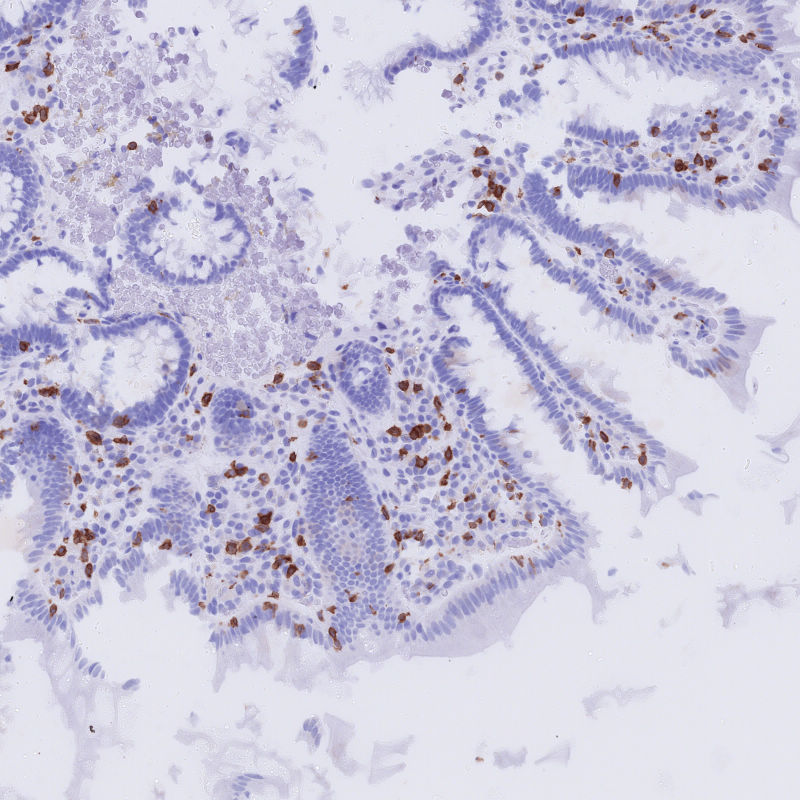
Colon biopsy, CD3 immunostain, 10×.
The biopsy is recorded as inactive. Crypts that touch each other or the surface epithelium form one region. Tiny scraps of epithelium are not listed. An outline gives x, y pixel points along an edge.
Epithelium makes up about 45% of the tissue, in 16 regions, 6 cut by the border.
Epithelium:
85,0 31,1 27,8 24,5 21,7 21,15 15,24 6,18 2,10 3,5 0,4 0,47 51,26 72,10 80,7
306,5 300,5 295,13 284,21 284,24 291,29 289,35 294,49 278,51 270,58 277,76 293,91 299,91 314,66 317,29
503,0 464,0 464,9 473,6 474,11 469,16 477,20 463,33 464,40 459,39 455,46 450,43 442,46 428,36 408,45 381,70 382,81 393,85 397,75 408,68 428,71 436,63 459,64 477,55 501,29
544,90 540,85 532,82 525,84 520,93 509,87 502,91 498,103 501,108 509,108 519,116 534,113 540,107 541,99 545,95
527,0 553,17 595,19 612,26 631,26 636,21 663,24 706,9 729,10 745,24 747,32 740,44 711,52 635,36 588,38 553,50 557,59 567,62 570,76 579,58 601,79 605,74 598,65 600,56 609,63 614,54 615,63 623,64 626,78 639,77 635,63 641,58 647,72 658,76 662,71 668,81 686,76 717,85 717,91 706,95 696,108 688,102 658,105 647,120 646,131 654,139 685,146 707,143 727,131 743,133 755,119 753,111 743,108 750,89 756,99 766,97 771,104 774,88 791,98 768,118 763,157 746,184 725,187 670,173 622,173 568,162 566,186 574,197 596,192 604,204 644,202 646,193 660,192 670,196 668,214 681,221 691,205 717,214 733,213 736,208 756,213 771,209 795,221 790,201 799,178 799,147 793,149 789,144 799,138 799,67 792,62 799,58 796,25 784,16 799,0 638,0 634,11 622,0
565,125 569,135 606,148 631,149 638,146 642,140 641,135 634,129 625,130 607,122 598,125 595,122 596,108 589,105 581,113 575,113
4,262 5,280 22,264 41,267 47,257 73,276 85,272 94,290 67,288 45,320 26,315 14,323 0,315 0,364 35,351 58,353 71,376 56,395 64,412 87,430 138,432 165,418 194,358 190,338 172,316 115,314 123,287 111,262 96,267 56,246 25,249; excluding 71,376 77,372 75,367 76,361 81,358 81,350 88,344 90,338 94,341 102,340 117,345 124,339 132,339 135,343 139,344 139,349 135,354 137,357 143,355 146,341 150,338 154,339 155,345 162,347 157,352 160,364 156,369 162,382 152,392 151,396 139,400 122,410 115,408 108,397 106,388 108,384 107,378 113,373 109,361 115,357 115,351 110,346 105,350 101,359 101,374 97,379 97,385 93,389 83,386
0,141 0,177 6,173 11,178 5,182 9,192 5,199 7,204 0,207 0,216 10,213 15,218 9,221 8,229 0,229 0,253 10,246 39,209 44,186 39,164 29,149
119,236 125,263 146,281 167,290 201,294 217,292 247,269 254,246 245,218 233,204 215,196 202,198 208,214 195,214 202,218 200,226 209,236 203,253 187,254 182,242 156,237 154,231 165,229 172,211 187,210 179,191 142,197 126,217
658,315 641,313 611,297 591,274 552,256 526,223 506,214 483,214 477,219 466,241 466,267 456,268 433,250 422,252 409,244 403,246 402,253 413,271 423,272 431,280 456,273 466,282 439,286 429,295 433,315 450,332 432,358 432,367 501,468 517,486 553,510 555,524 549,537 536,548 491,565 473,584 439,609 420,616 410,610 400,596 386,522 353,437 335,415 322,412 309,432 302,491 308,545 325,582 325,597 316,614 303,614 274,600 265,600 240,612 243,602 239,596 215,595 184,568 172,570 161,591 170,602 180,599 187,603 189,613 201,620 225,618 212,625 208,639 215,649 218,681 223,681 223,672 228,668 239,669 242,663 251,661 251,644 261,650 268,648 268,625 276,634 286,631 292,641 307,640 326,652 341,655 338,669 344,675 349,666 360,660 377,663 395,654 405,660 415,656 457,654 470,645 468,639 459,638 464,628 481,629 482,618 491,613 522,614 547,586 559,584 564,577 576,582 583,579 589,564 589,549 598,544 596,538 601,532 589,524 587,512 572,509 573,501 565,499 553,485 556,477 534,474 526,468 528,463 540,462 534,451 514,441 520,433 514,422 496,429 491,427 492,420 484,417 493,409 485,403 488,396 485,388 474,395 470,392 474,379 466,373 472,364 466,350 472,342 460,333 457,315 450,306 454,300 468,296 470,316 479,315 484,325 493,326 496,346 514,357 525,393 537,399 532,409 542,412 542,420 552,425 564,450 573,452 575,443 579,444 591,474 614,481 628,492 636,486 640,509 646,515 654,504 674,493 676,480 686,474 685,458 656,439 643,422 620,406 628,402 626,394 607,383 597,394 586,381 584,367 561,358 566,347 556,344 552,338 542,338 545,328 536,322 537,314 521,317 508,306 507,297 513,286 503,284 502,277 511,268 500,259 500,253 509,236 530,243 531,266 540,266 552,281 567,285 570,291 584,297 581,312 584,315 591,310 597,312 597,329 603,324 609,329 616,323 617,339 628,337 647,343 657,334; excluding 533,355 542,361 574,397 581,400 598,416 612,423 636,441 638,452 631,456 631,463 608,464 591,440 578,435 561,403 546,383 544,375 538,369 532,358
225,132 220,138 222,145 239,157 247,157 253,145 250,135 240,129 233,129
524,176 523,198 541,228 574,246 628,264 670,295 700,304 718,319 718,340 709,349 702,350 698,357 675,343 669,345 675,365 692,376 711,378 730,391 745,384 751,356 763,334 757,319 733,305 725,306 728,296 724,292 700,286 697,278 678,266 686,262 677,256 665,263 642,248 636,249 634,242 639,245 645,241 642,233 614,222 584,225 569,203 562,209 559,206 563,187 550,187 549,179 541,170 535,169
356,342 336,365 337,381 342,393 361,412 380,415 392,403 390,368 377,348
30,420 15,429 0,448 0,512 0,502 12,497 17,476 25,480 32,499 21,529 25,543 23,559 31,571 16,582 14,594 7,602 9,609 16,611 8,616 9,628 18,640 31,638 42,644 39,664 54,691 60,689 61,679 71,669 68,682 71,691 92,695 104,684 105,672 99,662 89,662 82,656 73,623 88,615 90,606 102,605 102,591 98,585 92,587 88,594 64,609 48,596 38,579 40,574 52,569 51,559 58,554 66,529 67,512 75,491 76,440 56,419
175,470 164,474 152,489 150,497 154,503 149,516 132,534 125,552 105,557 97,571 100,580 112,574 122,589 119,597 123,602 144,596 145,576 166,566 170,554 189,559 199,549 196,519 199,495 191,482
225,386 212,399 213,444 219,453 238,456 254,441 258,400 240,387